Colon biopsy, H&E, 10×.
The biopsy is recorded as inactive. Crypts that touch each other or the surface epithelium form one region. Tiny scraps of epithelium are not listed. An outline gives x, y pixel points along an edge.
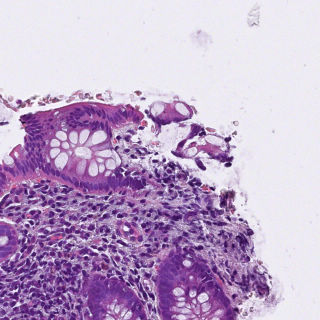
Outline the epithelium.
194,109 178,99 153,102 142,111 131,104 77,102 25,115 23,143 0,163 0,198 11,185 57,180 88,194 138,189 148,180 121,157 116,133 148,119 159,128 178,125
170,152 178,159 191,159 201,171 205,171 206,160 217,161 226,168 231,167 234,160 231,151 236,146 230,143 231,136 208,134 201,123 193,123 189,133 182,137
4,222 0,222 0,264 17,250 19,243 14,229
163,261 156,278 162,319 238,319 223,284 201,256 183,249
86,285 88,319 147,319 141,300 119,280 97,275
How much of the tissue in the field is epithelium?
About 35%.